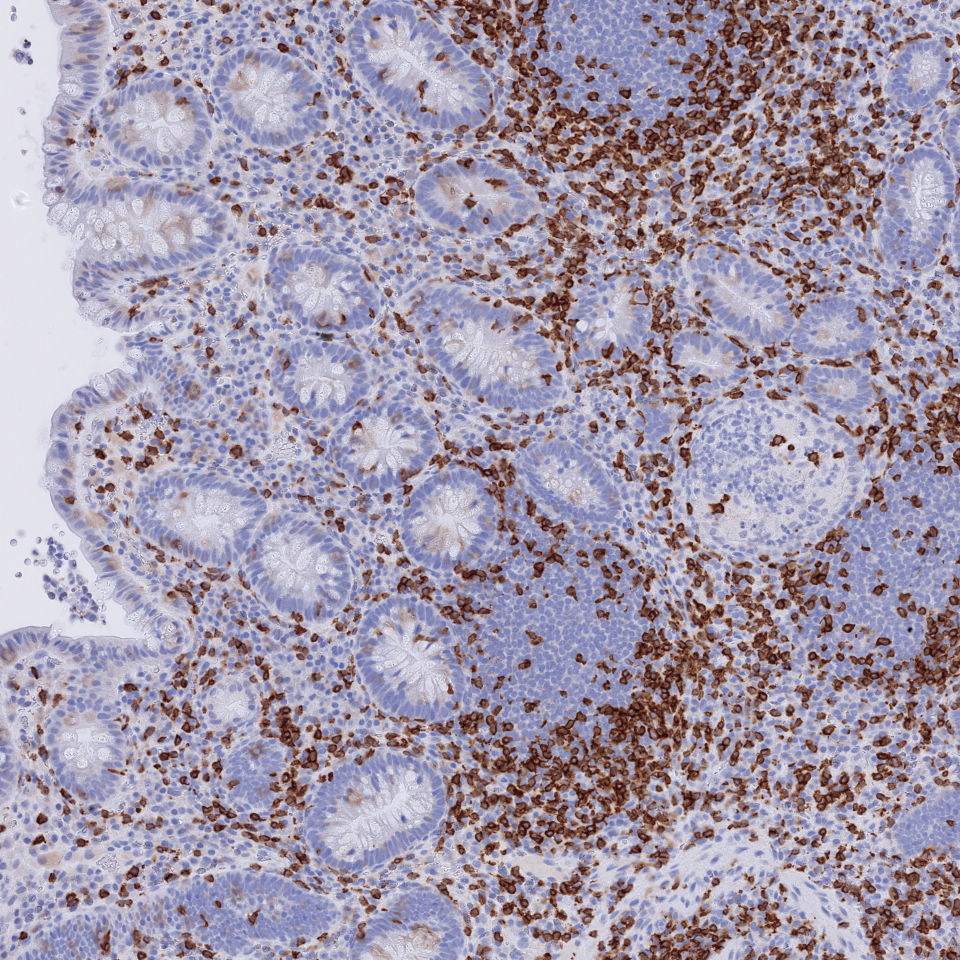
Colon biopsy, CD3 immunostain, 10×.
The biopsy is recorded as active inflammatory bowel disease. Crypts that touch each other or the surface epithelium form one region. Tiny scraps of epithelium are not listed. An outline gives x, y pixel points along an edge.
Epithelium:
(95, 0) (45, 0) (60, 29) (58, 94) (42, 125) (41, 200) (51, 224) (79, 237) (71, 294) (83, 317) (121, 334) (116, 349) (123, 366) (78, 387) (54, 411) (43, 470) (52, 506) (80, 539) (102, 598) (120, 605) (144, 636) (74, 638) (52, 625) (28, 625) (0, 635) (0, 807) (11, 798) (21, 766) (2, 708) (2, 683) (10, 668) (30, 655) (55, 656) (71, 667) (66, 692) (56, 698) (48, 719) (45, 756) (65, 793) (85, 804) (106, 804) (118, 794) (128, 768) (117, 681) (134, 667) (184, 653) (188, 643) (184, 624) (123, 569) (102, 528) (82, 506) (77, 441) (91, 416) (144, 389) (153, 389) (163, 407) (181, 417) (203, 398) (194, 368) (167, 348) (185, 329) (186, 314) (166, 305) (129, 305) (115, 289) (124, 278) (186, 269) (214, 256) (232, 224) (223, 207) (182, 183) (101, 181) (85, 174) (77, 160) (78, 135) (102, 93) (110, 46) (108, 17)
(100, 104) (109, 146) (132, 164) (151, 169) (192, 167) (207, 152) (212, 125) (199, 96) (182, 77) (149, 77); excluding (153, 106) (157, 108) (158, 118) (165, 121) (173, 111) (179, 111) (182, 115) (179, 121) (181, 134) (175, 136) (169, 143) (166, 143) (163, 148) (160, 148) (155, 141) (147, 138) (144, 130) (139, 128) (139, 122) (150, 115)
(219, 63) (211, 80) (228, 121) (252, 143) (289, 147) (326, 128) (329, 104) (317, 80) (298, 62) (250, 48)
(353, 24) (347, 36) (351, 60) (399, 118) (439, 130) (468, 130) (486, 122) (494, 108) (488, 79) (435, 23) (386, 1)
(934, 39) (905, 43) (892, 63) (887, 90) (895, 100) (911, 109) (923, 109) (936, 100) (951, 75) (950, 53)
(959, 107) (946, 120) (944, 132) (947, 146) (954, 159) (959, 163)
(270, 263) (266, 280) (272, 297) (305, 326) (355, 331) (379, 313) (375, 290) (352, 262) (322, 249) (287, 247)
(416, 186) (419, 207) (435, 222) (464, 235) (519, 229) (538, 216) (538, 205) (522, 182) (488, 161) (446, 162)
(693, 253) (688, 268) (695, 295) (724, 328) (752, 346) (782, 347) (805, 358) (865, 356) (877, 342) (870, 313) (852, 298) (827, 295) (800, 308) (764, 266) (713, 245)
(925, 147) (896, 159) (885, 190) (881, 258) (902, 272) (925, 272) (952, 219) (953, 245) (959, 261) (959, 197) (954, 172) (940, 153)
(275, 355) (272, 385) (282, 400) (300, 414) (314, 419) (344, 414) (369, 391) (365, 361) (344, 346) (294, 343)
(414, 294) (409, 315) (430, 358) (467, 395) (504, 412) (537, 411) (558, 399) (563, 361) (531, 315) (447, 284)
(646, 278) (617, 269) (586, 280) (576, 290) (567, 320) (576, 359) (627, 359) (646, 343) (653, 317) (653, 288)
(665, 348) (665, 364) (675, 377) (704, 391) (736, 385) (748, 372) (743, 350) (714, 332) (688, 330) (673, 337)
(801, 378) (800, 389) (809, 403) (835, 415) (863, 415) (879, 396) (874, 377) (854, 365) (820, 364) (809, 368)
(139, 488) (139, 528) (161, 547) (206, 565) (244, 565) (265, 601) (298, 622) (321, 624) (345, 604) (348, 558) (312, 519) (269, 514) (255, 489) (213, 473) (165, 472); excluding (187, 507) (190, 505) (195, 508) (200, 498) (204, 502) (219, 500) (228, 506) (226, 522) (231, 526) (231, 532) (228, 534) (222, 531) (217, 536) (204, 538) (198, 537) (194, 532) (187, 532) (185, 529)
(378, 399) (346, 421) (331, 449) (336, 464) (358, 486) (385, 491) (422, 471) (437, 448) (438, 435) (421, 410)
(465, 469) (425, 481) (401, 517) (401, 535) (410, 555) (441, 571) (461, 571) (478, 559) (495, 532) (498, 498) (480, 475)
(525, 453) (521, 470) (550, 510) (580, 527) (608, 525) (618, 518) (618, 492) (593, 456) (560, 440) (546, 441)
(658, 401) (652, 401) (645, 405) (637, 414) (634, 427) (641, 438) (652, 444) (664, 440) (670, 434) (674, 424) (673, 412)
(737, 398) (693, 428) (683, 455) (686, 518) (707, 542) (729, 552) (799, 553) (850, 507) (860, 468) (857, 440) (787, 400); excluding (716, 417) (755, 406) (776, 408) (837, 445) (843, 476) (836, 509) (812, 530) (779, 545) (732, 544) (703, 527) (703, 490) (692, 482) (694, 447)
(391, 597) (369, 612) (357, 632) (356, 662) (378, 703) (403, 720) (446, 718) (466, 691) (452, 631) (434, 607)
(249, 680) (229, 679) (211, 685) (201, 694) (208, 719) (227, 735) (238, 734) (258, 720) (258, 693)
(250, 740) (229, 759) (226, 781) (235, 796) (254, 806) (269, 806) (279, 794) (283, 754) (272, 739)
(432, 765) (378, 751) (334, 767) (321, 782) (306, 821) (311, 847) (324, 864) (338, 873) (394, 863) (423, 841) (448, 803) (444, 781); excluding (415, 787) (414, 794) (410, 797) (406, 804) (406, 808) (409, 812) (407, 815) (401, 811) (392, 819) (384, 819) (381, 817) (368, 819) (366, 821) (368, 827) (367, 830) (359, 826) (355, 832) (356, 838) (348, 844) (342, 843) (348, 833) (345, 828) (348, 823) (364, 816) (371, 808) (376, 809) (380, 805) (384, 805) (388, 800) (393, 800) (399, 793) (401, 784) (406, 786) (413, 785)
(343, 913) (324, 895) (268, 871) (227, 871) (171, 885) (125, 907) (98, 906) (75, 915) (14, 959) (98, 959) (131, 940) (172, 929) (236, 957) (257, 942) (312, 940) (335, 927)
(462, 913) (446, 894) (422, 886) (395, 898) (353, 931) (350, 958) (460, 959)
(959, 785) (943, 788) (908, 811) (895, 825) (893, 837) (902, 854) (911, 859) (934, 859) (953, 853) (959, 846)
Epithelium makes up about 30% of the tissue, in 28 regions, 7 cut by the border.